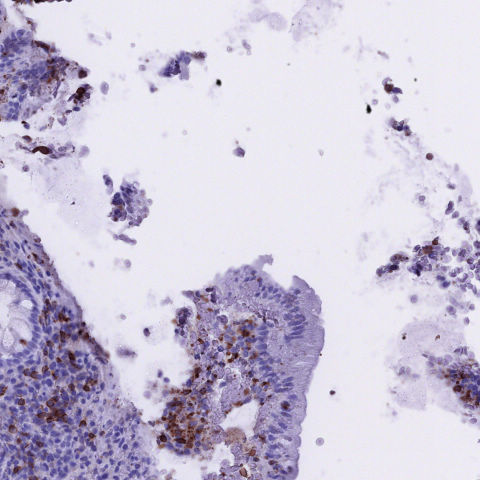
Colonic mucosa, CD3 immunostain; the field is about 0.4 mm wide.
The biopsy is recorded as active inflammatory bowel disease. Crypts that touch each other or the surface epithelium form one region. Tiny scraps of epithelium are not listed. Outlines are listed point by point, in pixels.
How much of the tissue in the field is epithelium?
About 20%.
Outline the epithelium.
0,0 0,118 9,122 28,118 50,96 63,62 36,47 30,29 11,28
4,271 0,272 0,303 4,297 9,300 6,304 8,320 5,323 0,320 0,367 10,367 36,349 41,316 39,303 28,285 18,276
259,260 229,269 216,290 230,306 247,303 257,323 251,358 258,402 253,435 264,479 296,479 307,393 325,343 322,304 307,282 295,277 284,287